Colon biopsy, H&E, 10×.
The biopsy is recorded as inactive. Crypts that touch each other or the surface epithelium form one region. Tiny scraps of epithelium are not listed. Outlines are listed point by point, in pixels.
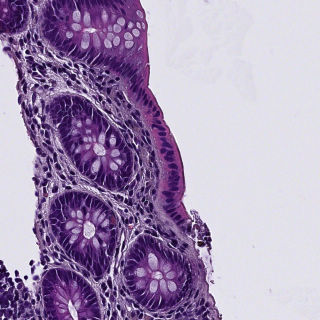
Epithelium:
(0, 0) (0, 32) (12, 35) (23, 30) (30, 16) (30, 7) (27, 0)
(49, 0) (40, 13) (45, 40) (63, 56) (118, 79) (153, 140) (161, 167) (159, 206) (183, 236) (191, 236) (183, 159) (150, 87) (148, 25) (140, 0)
(50, 100) (45, 110) (76, 169) (108, 190) (124, 188) (132, 178) (136, 161) (120, 131) (81, 96) (61, 94)
(61, 194) (50, 204) (50, 230) (71, 258) (102, 276) (109, 270) (118, 245) (118, 218) (96, 195) (84, 191)
(144, 235) (126, 255) (123, 276) (129, 292) (141, 306) (151, 312) (162, 312) (190, 299) (207, 278) (197, 260)
(44, 277) (41, 292) (46, 319) (103, 319) (99, 298) (83, 277) (66, 268) (55, 268)
Epithelium makes up about 55% of the tissue, in 6 regions, 3 cut by the border.